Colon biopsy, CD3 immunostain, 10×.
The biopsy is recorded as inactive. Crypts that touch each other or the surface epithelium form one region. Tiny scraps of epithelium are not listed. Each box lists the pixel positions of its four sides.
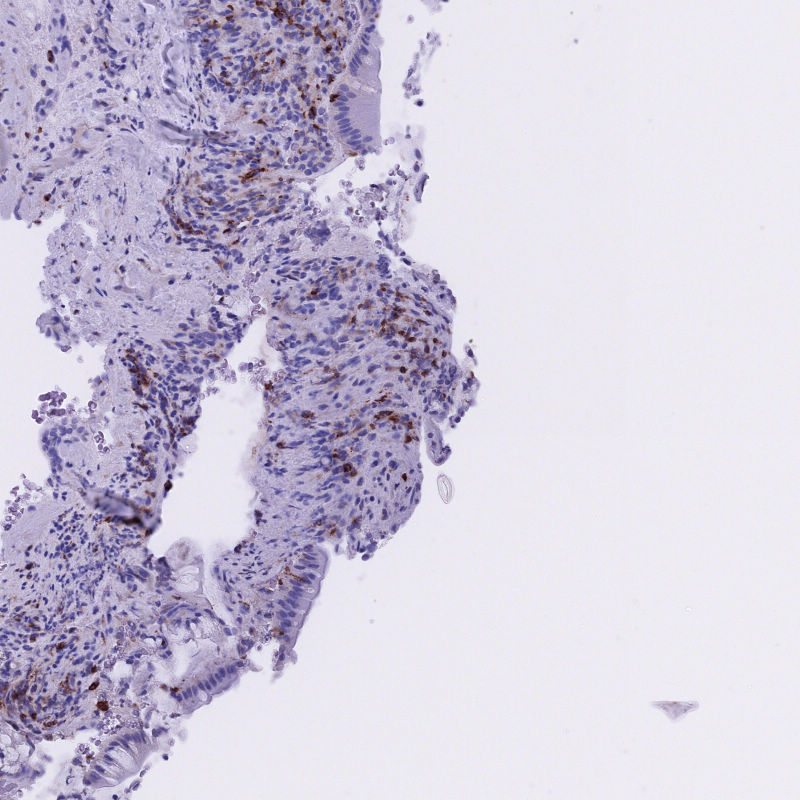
Epithelium makes up about 10% of the tissue, in 5 regions, 2 cut by the border.
Epithelium:
left=328, top=0, right=384, bottom=165
left=153, top=541, right=258, bottom=717
left=273, top=537, right=330, bottom=670
left=0, top=712, right=34, bottom=778
left=81, top=725, right=169, bottom=794